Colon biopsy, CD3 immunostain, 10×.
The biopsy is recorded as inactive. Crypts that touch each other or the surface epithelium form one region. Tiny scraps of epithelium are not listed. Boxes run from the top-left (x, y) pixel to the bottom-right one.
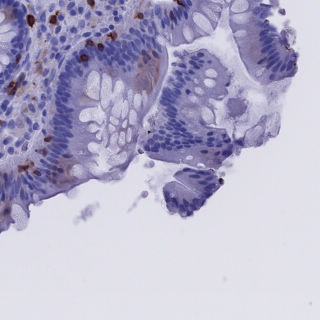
Epithelium:
(0, 0) to (298, 236)
(0, 0) to (29, 91)
Epithelium makes up about 75% of the tissue, in 2 regions, 2 cut by the border.